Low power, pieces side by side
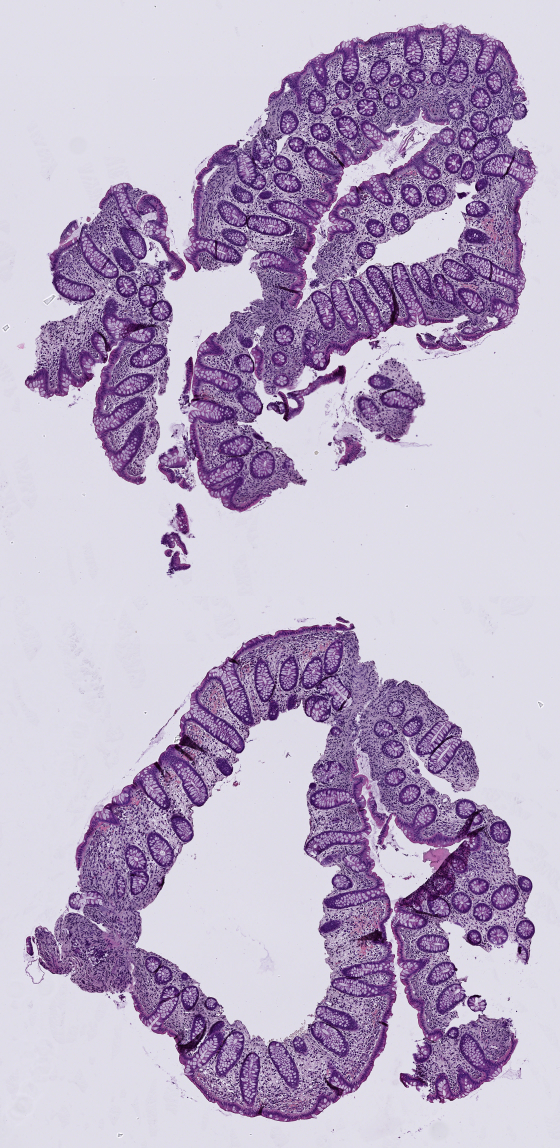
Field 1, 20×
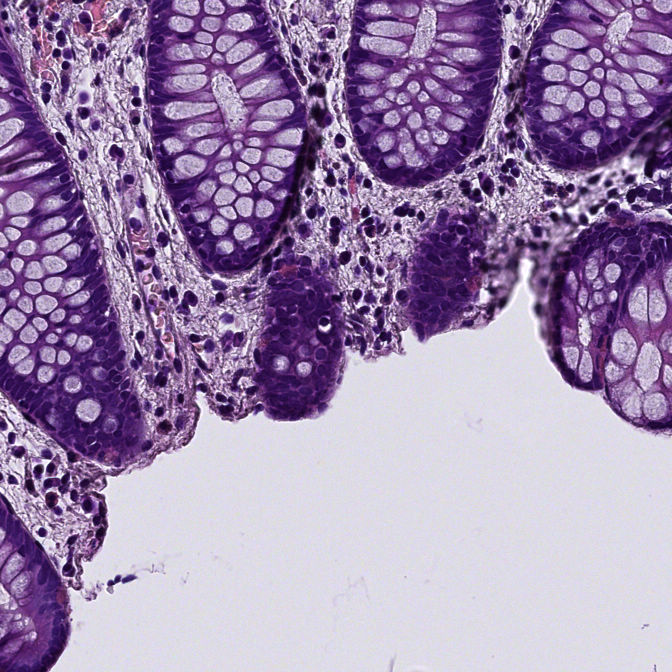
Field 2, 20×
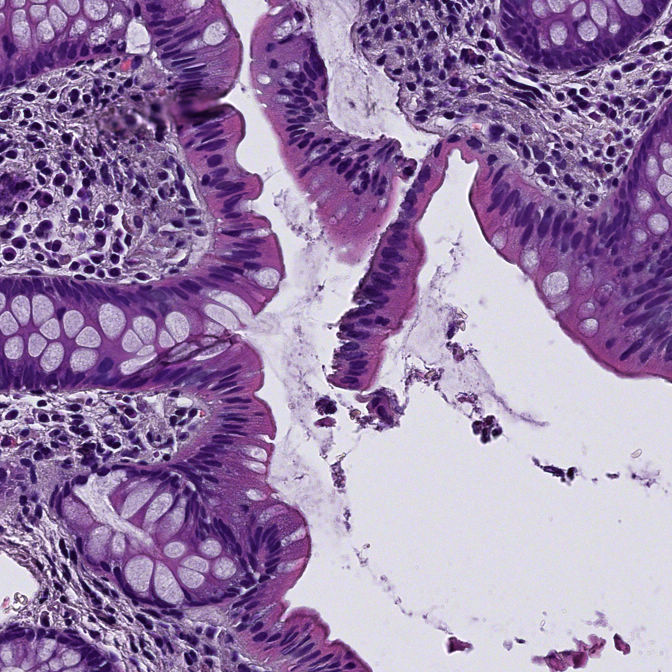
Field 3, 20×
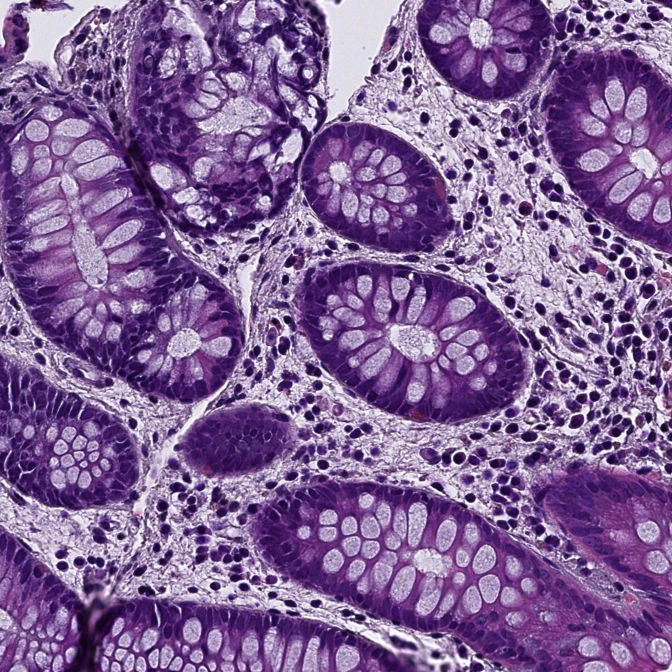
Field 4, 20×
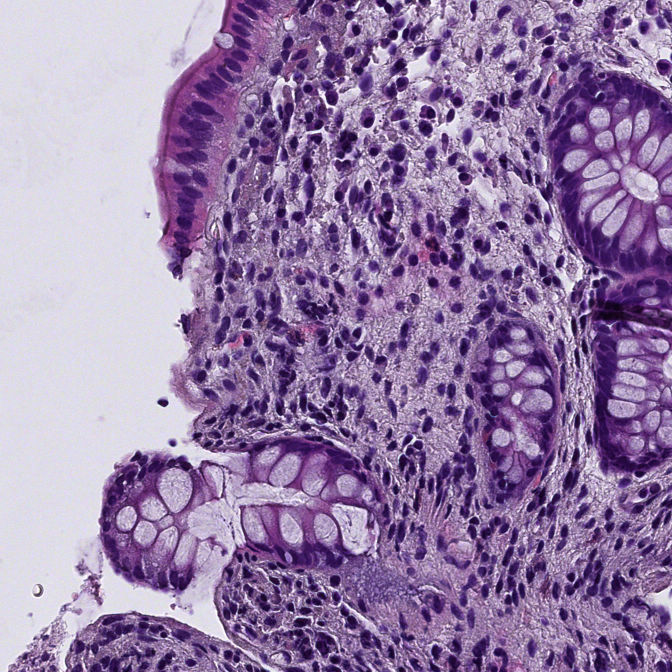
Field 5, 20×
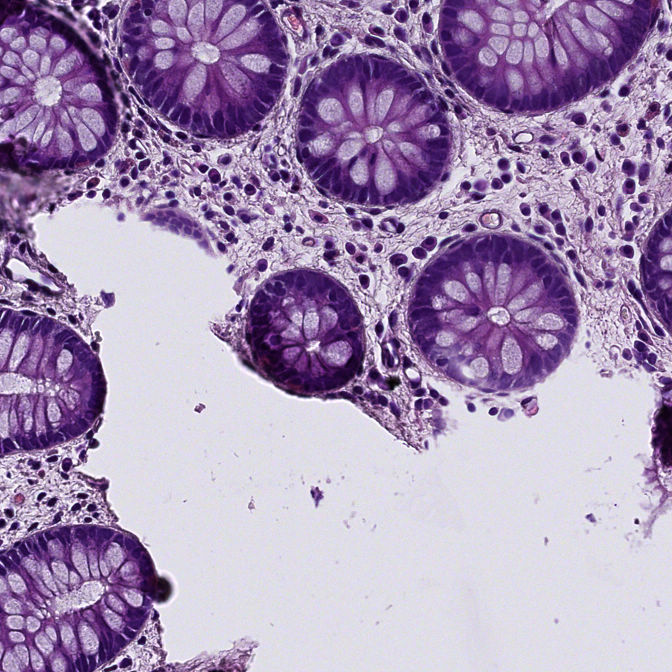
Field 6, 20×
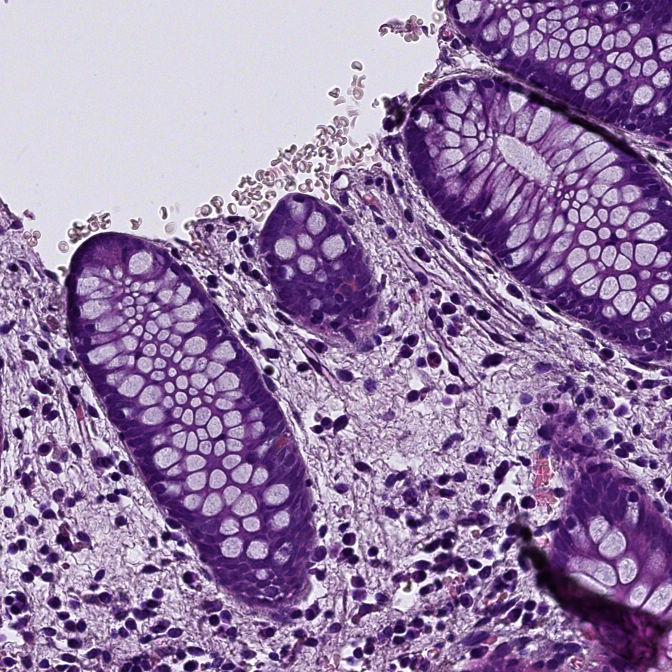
Colon biopsy, hematoxylin and eosin, low and high power.
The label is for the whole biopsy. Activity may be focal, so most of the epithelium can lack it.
Colonic mucosa without active inflammation.